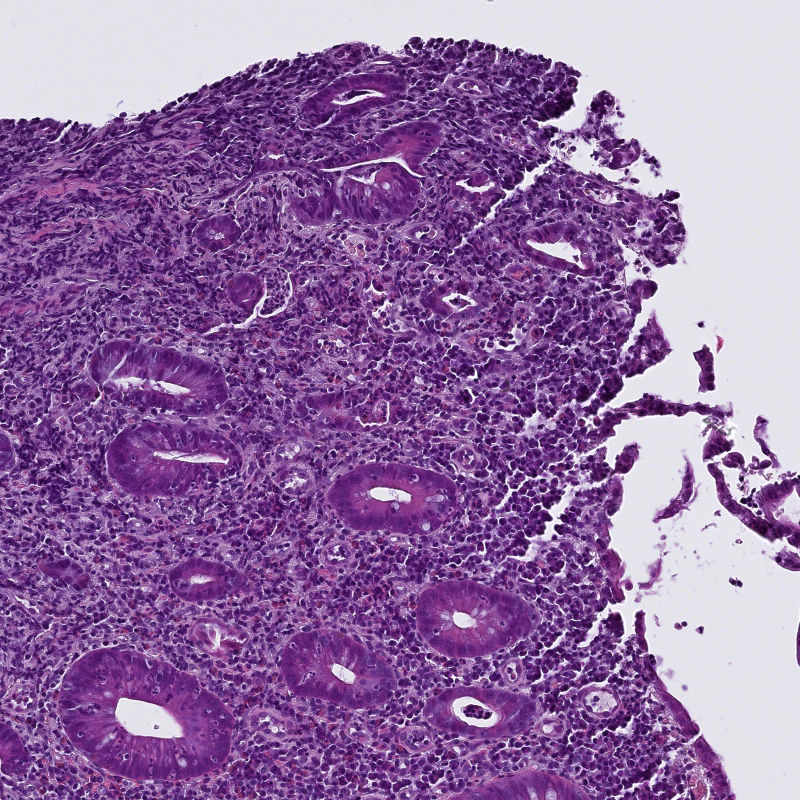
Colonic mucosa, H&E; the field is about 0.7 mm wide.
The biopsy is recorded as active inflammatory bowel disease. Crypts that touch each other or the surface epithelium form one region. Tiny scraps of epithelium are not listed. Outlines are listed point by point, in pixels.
Epithelium:
442,132 438,125 418,120 319,161 267,156 253,164 247,178 295,172 315,191 289,202 298,220 308,226 341,220 389,223 415,207 421,192 415,173 439,144
408,80 382,72 344,77 322,88 302,109 316,125 328,121 339,124 397,101
228,216 216,216 200,224 195,236 203,247 217,252 229,248 238,241 240,228
450,183 450,191 455,197 468,202 486,199 497,192 500,186 500,181 489,173 481,171 463,173 454,178
521,241 525,255 538,264 585,278 597,272 592,246 574,224 560,222 533,229; excluding 531,243 532,242 538,244 565,243 568,244 572,248 578,250 580,253 578,255 575,255 573,258 574,261 571,262 564,258 554,256 533,247 531,245
89,365 91,381 108,394 183,416 215,413 228,396 216,365 165,347 118,340 100,347
241,274 234,278 228,286 228,295 235,306 249,314 260,302 264,289 259,278 250,274
423,301 426,308 439,317 458,321 477,317 492,306 492,300 484,290 470,283 460,282 443,283 433,289
654,281 639,279 627,287 629,307 632,315 636,316 642,310 642,301 652,297 658,289
652,316 647,320 636,339 641,345 659,342 664,337 664,331 656,319
705,346 695,353 695,358 702,371 700,388 704,391 710,391 715,387 714,360 710,350
108,460 114,479 141,497 178,497 204,481 233,475 243,463 238,448 221,434 175,422 130,427 112,444
414,414 395,396 379,389 314,394 297,406 298,415 309,427 345,433 382,429 404,422
329,494 338,515 353,528 413,537 437,530 458,500 448,478 403,463 363,465 341,477
636,443 628,445 616,457 614,467 608,466 606,468 606,490 609,498 598,505 597,520 592,525 597,536 594,542 600,564 606,571 605,586 609,590 610,601 613,604 622,602 625,599 624,592 631,591 634,586 629,578 624,577 625,569 621,559 609,547 611,541 610,529 613,527 611,517 620,509 623,501 624,488 620,476 631,470 640,455
690,461 688,460 685,462 681,487 678,494 670,500 669,504 664,509 657,513 653,520 654,523 657,524 662,520 673,518 685,508 693,493 695,482 694,469
714,427 712,429 712,434 706,443 703,458 705,460 709,460 721,453 726,453 727,455 723,460 725,466 729,468 742,467 745,462 743,457 740,454 731,450 733,443 726,438 725,432 721,429
707,466 715,480 718,498 731,515 762,537 770,541 785,539 790,545 799,550 799,528 792,524 782,523 775,518 775,512 794,491 799,498 798,480 784,480 763,487 755,498 762,511 762,514 757,516 750,508 739,504 733,498 718,464 710,463
41,565 40,570 45,576 61,584 80,589 88,583 87,575 68,559 46,561
169,575 176,593 195,603 220,599 237,591 241,582 235,570 199,557 181,563
188,630 196,645 214,656 225,659 233,658 249,640 247,633 242,629 229,627 212,618 198,618
284,648 281,671 298,695 361,709 392,693 395,678 385,659 345,635 303,633
417,605 423,637 434,649 454,657 483,656 529,633 537,619 532,606 521,598 468,580 432,587
638,612 635,616 636,620 634,624 636,643 638,646 636,651 640,663 647,672 653,689 661,701 674,715 681,728 681,735 687,740 693,738 696,739 693,744 694,751 706,768 708,777 711,781 711,793 714,799 736,799 723,770 719,756 700,735 699,726 692,720 681,702 668,691 667,687 655,669 657,662 655,656 649,653 648,644 645,638 645,613 642,611
774,558 776,563 783,568 792,572 799,572 799,555 797,552 783,549
0,722 1,768 8,774 20,775 26,771 29,765 29,755 19,735 9,726
67,674 64,727 101,767 136,781 186,780 226,761 234,718 192,676 115,648 90,653; excluding 121,699 143,701 164,708 179,725 180,735 175,738 132,734 117,718 116,710
424,709 441,730 481,740 521,733 540,715 538,704 524,694 466,686 438,693; excluding 453,703 455,700 460,698 472,698 476,700 477,703 476,704 469,704 466,706 464,706 461,709 463,714 468,718 474,718 478,720 481,719 487,720 493,714 495,714 497,716 497,720 491,726 478,726 473,724 469,724 467,722 462,720 455,714 453,709
590,799 572,784 537,770 496,780 449,799
Epithelium makes up about 20% of the tissue, in 29 regions, 5 cut by the border.